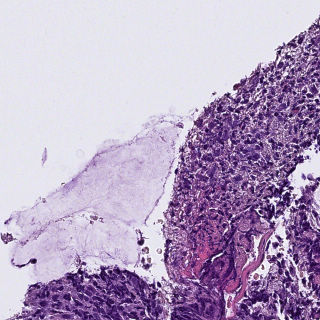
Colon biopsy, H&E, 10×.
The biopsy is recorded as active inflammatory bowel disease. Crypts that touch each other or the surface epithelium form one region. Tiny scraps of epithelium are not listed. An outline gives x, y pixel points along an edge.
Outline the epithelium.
There is no epithelium in this field.